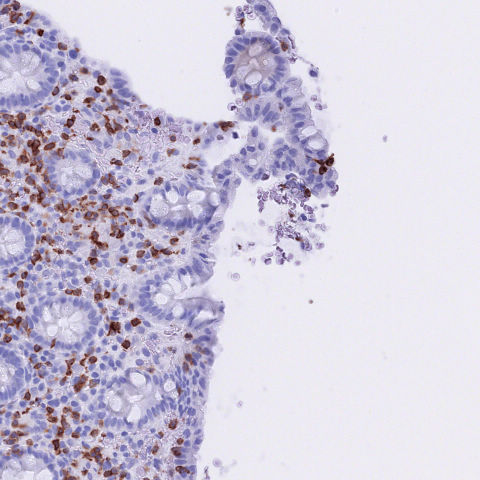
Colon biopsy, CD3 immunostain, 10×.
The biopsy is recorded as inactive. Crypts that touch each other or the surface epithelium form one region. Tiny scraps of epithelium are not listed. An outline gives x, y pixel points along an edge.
Epithelium:
1,44 0,85 4,80 12,78 14,72 18,72 22,80 14,80 13,89 0,89 0,109 23,109 45,101 58,79 55,60 33,45 21,42
269,0 245,0 264,32 236,37 224,55 224,73 242,100 235,123 255,124 245,145 213,168 199,156 190,162 183,180 166,182 143,195 141,215 148,226 193,236 184,264 169,266 133,287 143,313 185,329 182,354 165,370 129,369 106,384 91,406 98,423 114,430 141,430 168,418 174,444 166,479 196,479 216,358 213,348 219,344 217,332 223,321 222,304 205,292 178,298 169,280 176,280 182,293 212,277 223,213 243,178 266,181 294,172 319,198 339,191 329,141 313,119 303,81 289,69 289,60 298,56 295,39
8,214 0,214 0,269 23,262 35,244 30,227
37,161 37,172 53,192 64,196 82,196 100,175 95,160 76,147 62,147
4,347 0,347 0,404 13,399 25,383 25,366 21,358
14,324 42,346 78,352 92,341 101,326 101,318 86,299 60,295 47,296
0,455 0,479 21,479 26,471 33,471 36,479 36,475 45,469 51,474 51,479 59,479 55,462 43,451 14,448
Epithelium makes up about 40% of the tissue, in 7 regions, 5 cut by the border.